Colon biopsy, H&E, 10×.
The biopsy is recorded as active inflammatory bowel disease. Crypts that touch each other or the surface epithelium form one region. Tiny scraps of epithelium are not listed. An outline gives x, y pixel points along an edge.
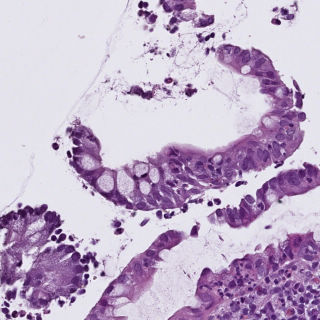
Epithelium:
305,94 293,78 293,87 288,87 261,51 226,43 216,50 218,61 255,81 268,100 268,110 250,134 217,150 174,145 145,161 111,168 103,163 97,137 80,126 71,135 71,164 109,201 134,211 155,210 159,218 169,219 174,209 188,210 192,197 203,191 202,183 220,189 241,174 257,172 289,158 304,138 301,123 307,118 302,110
160,0 164,10 172,16 177,26 182,22 191,22 195,28 203,29 215,23 214,14 197,10 197,0
26,207 0,220 5,247 0,254 0,284 12,286 22,281 31,305 44,308 77,291 85,267 79,253 66,243 57,214 45,206
184,233 169,230 136,256 105,289 86,319 126,319 119,311 150,289 159,263 164,261 164,254 184,240
319,237 314,231 291,234 260,253 236,258 226,269 214,272 204,268 194,290 195,303 168,319 207,319 217,305 242,288 251,287 260,277 267,277 289,262 319,259
319,164 306,163 300,168 280,173 254,194 248,194 238,205 228,206 218,214 221,221 235,229 245,227 285,199 319,187
Epithelium makes up about 55% of the tissue, in 6 regions, 5 cut by the border.